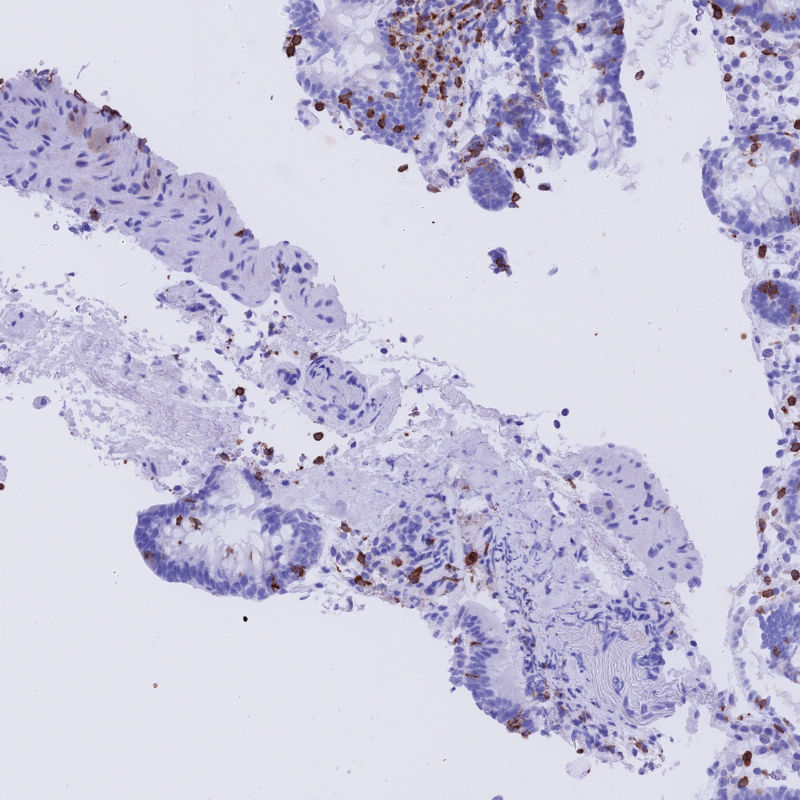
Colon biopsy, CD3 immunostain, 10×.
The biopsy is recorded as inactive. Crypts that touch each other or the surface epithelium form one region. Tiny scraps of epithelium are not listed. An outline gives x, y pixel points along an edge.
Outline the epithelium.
289,0 288,55 297,84 374,141 413,150 429,130 434,105 403,57 386,3 324,0 322,12 314,0; excluding 379,57 375,62 372,62 371,63 367,63 366,62 360,67 354,66 354,70 351,73 348,68 348,61 344,53 344,51 347,50 348,53 351,54 360,46 363,48 362,53 365,56 368,56 371,54 375,54
514,0 514,52 524,79 545,98 556,136 542,130 546,116 528,97 494,90 482,139 505,160 531,162 578,154 590,136 589,169 616,165 637,143 621,83 623,7 618,0; excluding 588,60 591,68 596,72 596,75 592,79 591,86 579,96 579,107 576,112 575,105 573,103 567,103 562,98 562,92 557,87 559,83 564,86 567,85 566,80 568,76 560,71 567,66 572,70 581,72
702,0 726,15 749,20 762,31 775,35 799,33 799,0
479,159 468,172 470,195 483,209 499,211 512,199 513,184 501,166 487,159
704,156 701,191 709,211 721,223 751,236 799,233 799,146 775,133 749,131; excluding 768,169 767,178 765,182 759,187 755,186 751,194 738,192 728,198 725,198 723,196 725,187 728,188 730,184 737,183 740,179 744,177 753,177 754,170 757,168 764,166
753,288 751,304 754,313 761,320 776,327 789,327 799,323 799,291 794,286 784,281 763,281
138,516 133,539 146,566 219,597 284,595 325,550 321,519 284,506 262,471 239,463 213,466 198,490; excluding 259,523 258,530 249,528 247,537 238,543 233,542 227,544 217,529 220,523 225,527 228,521 234,520 240,515 244,515 250,522 257,521
799,465 788,476 781,491 782,509 786,521 799,535
457,603 452,622 465,636 469,651 464,687 485,715 509,733 529,738 538,731 537,709 514,674 504,626 479,602
735,616 731,620 728,642 738,681 745,691 745,696 750,703 754,704 763,712 773,714 775,711 771,705 771,701 768,698 763,697 752,687 750,679 746,674 747,662 740,655 748,644 744,632 744,626 748,621 748,617 745,615
777,602 769,610 768,615 759,620 760,647 767,650 769,654 766,661 767,667 791,683 799,685 799,664 793,663 794,657 799,656 799,593
799,789 785,784 744,788 731,799 799,799
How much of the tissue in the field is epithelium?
About 25%.